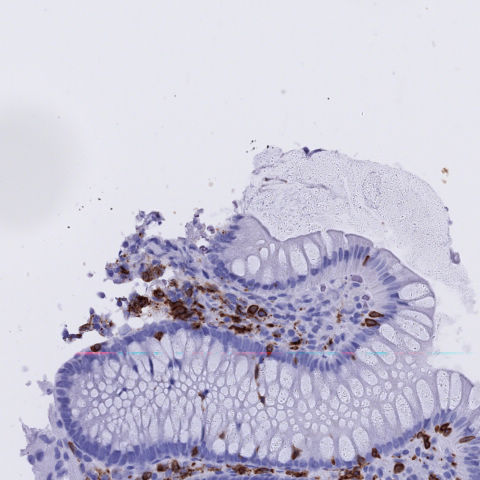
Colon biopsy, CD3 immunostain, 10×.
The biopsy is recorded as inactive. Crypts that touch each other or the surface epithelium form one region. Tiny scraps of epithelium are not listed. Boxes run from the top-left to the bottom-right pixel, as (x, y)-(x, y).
Epithelium:
(54, 207)-(479, 479)
(191, 474)-(325, 479)
Epithelium makes up about 60% of the tissue, in 2 regions, 2 cut by the border.